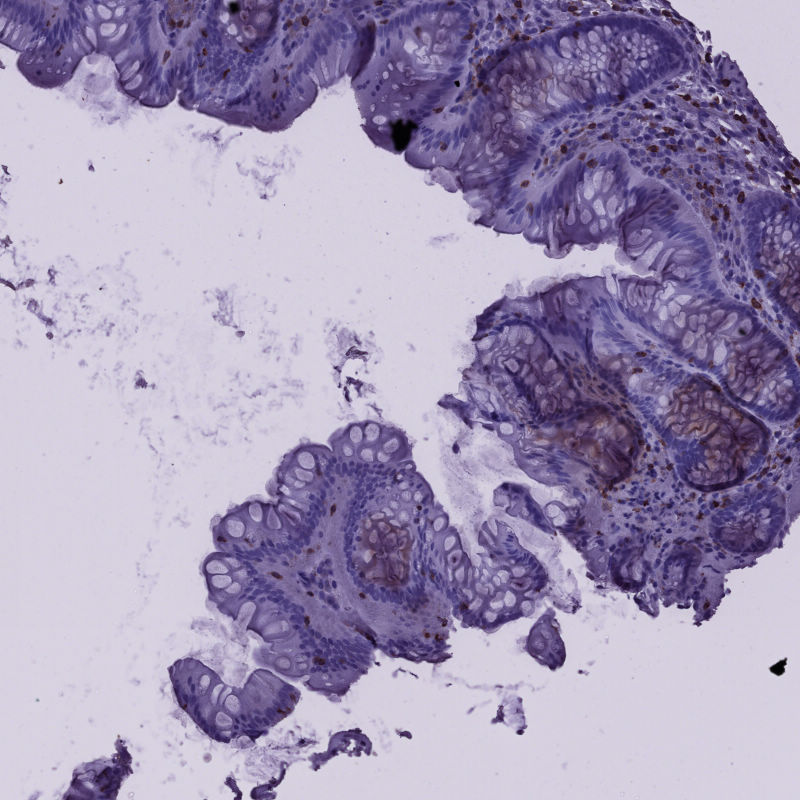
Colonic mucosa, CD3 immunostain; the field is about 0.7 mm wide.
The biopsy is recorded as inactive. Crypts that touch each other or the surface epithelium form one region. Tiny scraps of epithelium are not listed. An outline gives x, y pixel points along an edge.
Epithelium makes up about 70% of the tissue, in 8 regions, 3 cut by the border.
Epithelium:
0,0 0,44 35,86 63,86 84,62 105,60 136,105 177,101 230,125 278,132 347,79 370,140 459,191 477,225 554,255 614,242 632,274 580,276 490,305 475,319 458,395 437,401 492,434 529,478 563,494 540,501 528,485 505,480 492,493 495,505 561,534 613,586 636,591 651,572 646,544 610,537 601,510 604,488 631,476 644,436 580,389 561,349 579,353 641,416 698,491 739,485 765,462 772,434 748,410 772,423 798,412 793,354 728,295 707,233 683,199 652,180 635,181 625,155 606,145 588,148 549,186 529,178 547,133 563,120 690,69 687,50 660,24 598,16 497,48 469,110 447,123 440,114 465,72 475,29 455,1 419,3 376,22 368,16 375,0 329,0 307,44 289,58 278,41 283,0 210,0 173,49 161,38 155,0; excluding 634,331 639,330 652,337 673,356 693,367 707,371 712,374 718,380 718,382 714,383 702,375 690,373 683,369 678,369 667,365 650,350 644,347 635,337
758,190 746,198 741,212 747,257 769,297 799,331 799,209 775,191
545,567 498,519 495,532 488,521 475,531 476,563 406,433 352,422 326,444 293,449 268,484 270,500 236,505 212,527 214,550 200,565 207,597 263,641 260,666 235,687 182,658 169,670 172,692 208,737 245,748 293,711 296,683 341,696 378,648 438,664 449,658 454,620 491,632 533,617 549,595; excluding 318,540 324,542 324,558 335,561 347,610 333,611 306,597 293,580 292,572 299,559
777,489 759,484 725,497 709,521 716,544 744,557 768,551 785,526 785,496
548,608 529,630 525,649 538,663 555,670 564,664 566,647 556,612
691,544 679,545 671,550 661,567 661,590 664,595 675,600 686,597 693,590 696,576 706,557 698,547
123,742 117,741 116,752 110,758 103,756 83,764 74,774 62,799 115,799 124,779 132,771 129,766 131,757 122,745
372,743 357,726 341,729 329,734 327,747 323,753 315,753 310,758 313,767 316,769 321,763 340,753 359,757 362,753 366,755 375,754 372,750